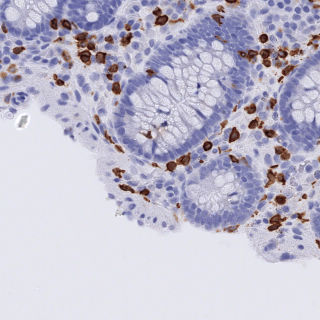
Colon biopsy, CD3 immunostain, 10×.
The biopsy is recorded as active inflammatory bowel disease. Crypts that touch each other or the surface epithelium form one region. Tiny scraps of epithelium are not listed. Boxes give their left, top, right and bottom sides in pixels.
Epithelium:
left=0, top=0, right=125, bottom=41
left=113, top=11, right=256, bottom=163
left=277, top=47, right=319, bottom=147
left=181, top=155, right=262, bottom=231
Epithelium makes up about 40% of the tissue, in 4 regions, 2 cut by the border.